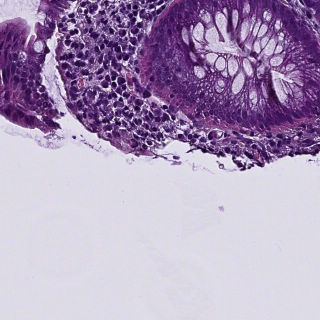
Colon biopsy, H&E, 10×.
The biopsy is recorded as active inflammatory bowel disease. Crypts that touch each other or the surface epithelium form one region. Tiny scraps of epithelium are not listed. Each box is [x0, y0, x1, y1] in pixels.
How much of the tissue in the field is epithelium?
About 55%.
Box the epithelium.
[0, 0, 78, 133]
[142, 0, 319, 132]